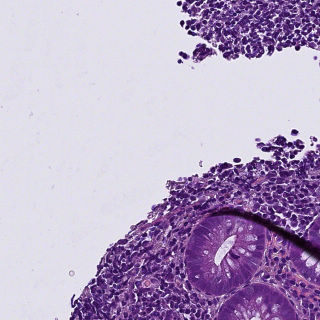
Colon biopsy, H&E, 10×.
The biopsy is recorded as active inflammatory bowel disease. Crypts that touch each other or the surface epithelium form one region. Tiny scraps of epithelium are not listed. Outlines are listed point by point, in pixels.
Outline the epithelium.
240,208 212,211 189,241 186,270 193,284 205,293 216,296 237,288 252,277 262,262 267,243 264,225 259,217
319,218 290,250 290,259 298,272 319,285
217,318 299,319 287,298 265,284 256,284 238,292 222,306
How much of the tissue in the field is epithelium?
About 20%.